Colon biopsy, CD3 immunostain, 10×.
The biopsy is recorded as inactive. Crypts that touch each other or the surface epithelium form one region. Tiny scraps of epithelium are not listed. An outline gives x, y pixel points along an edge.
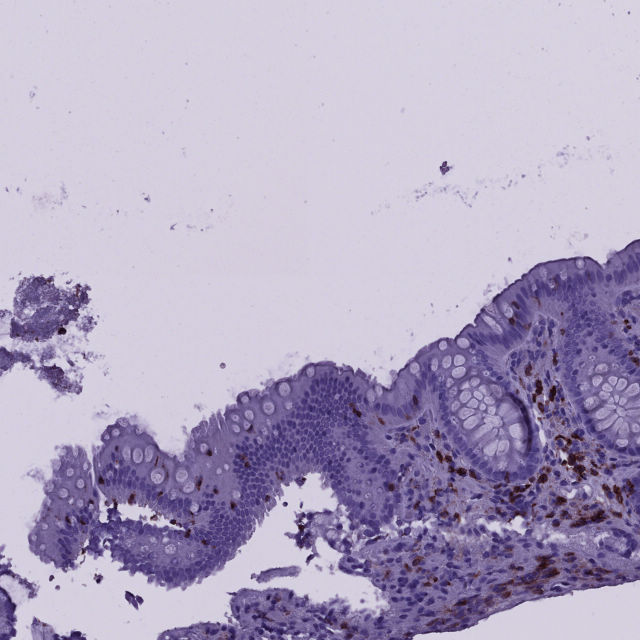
Epithelium:
639,239 602,262 576,256 539,264 455,336 423,347 387,384 332,361 309,363 242,392 200,422 179,454 117,421 101,434 93,471 83,448 64,450 30,549 64,570 96,533 131,572 187,585 231,559 283,487 309,474 362,524 389,521 401,493 382,429 428,407 484,476 526,480 541,447 504,360 541,315 558,324 559,375 589,433 616,454 639,456 639,359 612,307 619,290 639,284; excluding 101,499 104,497 116,504 146,506 181,523 183,526 181,528 156,526 131,519 113,523 104,522 101,519
0,560 0,639 11,639 15,634 16,606 3,583 8,570
32,630 33,639 87,639 79,634 61,635 44,621 36,624
594,533 592,548 604,563 619,571 639,571 639,543 624,529 608,525
Epithelium makes up about 50% of the tissue, in 4 regions, 4 cut by the border.